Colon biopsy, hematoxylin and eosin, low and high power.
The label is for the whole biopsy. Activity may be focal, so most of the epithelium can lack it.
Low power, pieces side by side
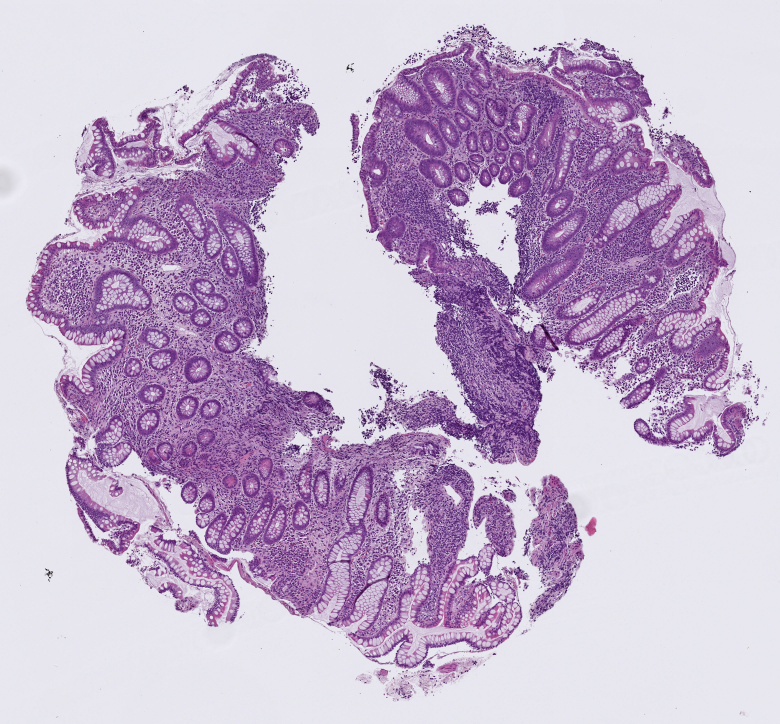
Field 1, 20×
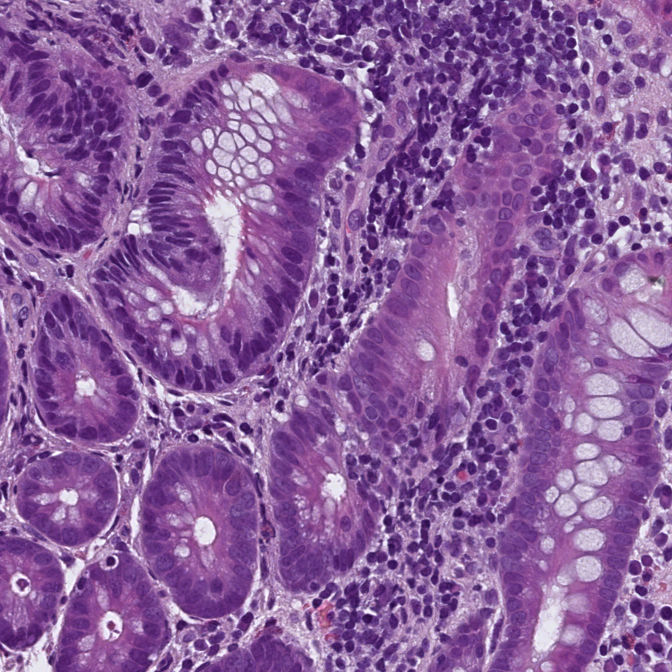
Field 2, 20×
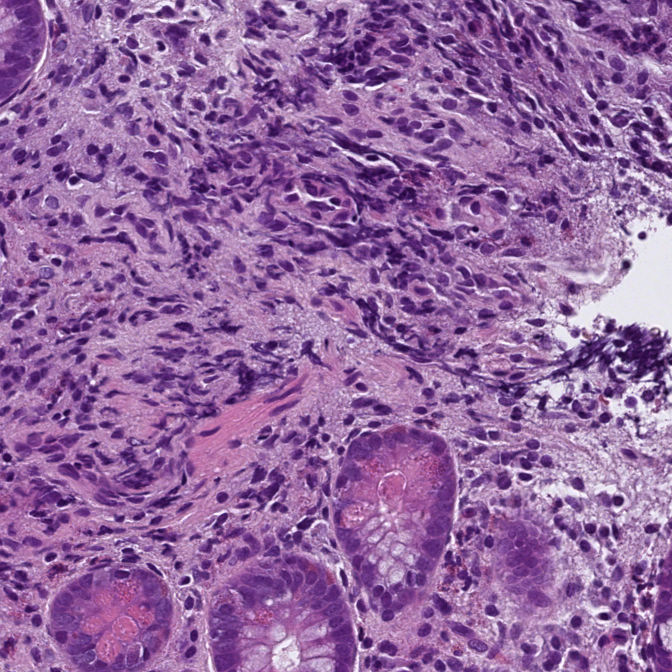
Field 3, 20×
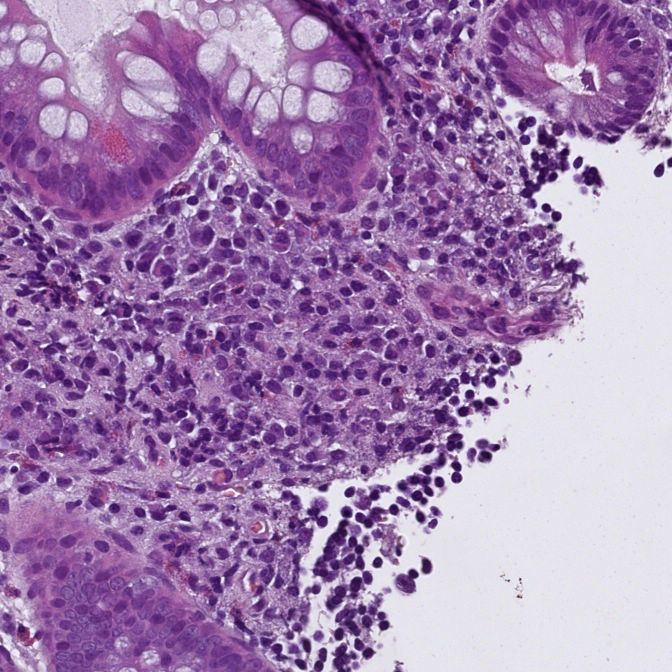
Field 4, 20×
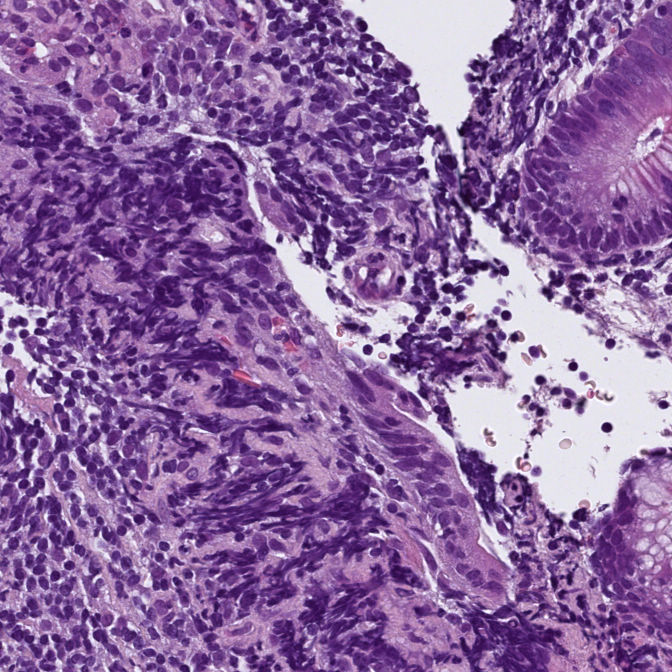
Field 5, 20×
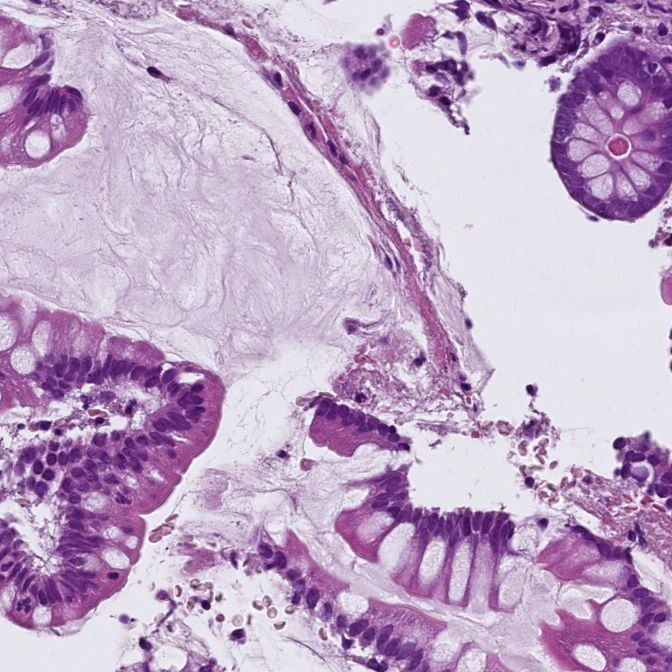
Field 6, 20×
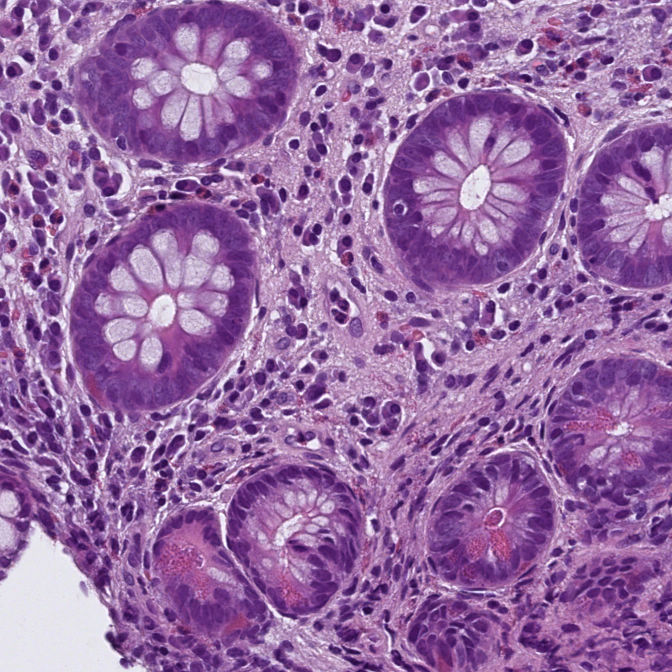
Inflammatory bowel disease, active.